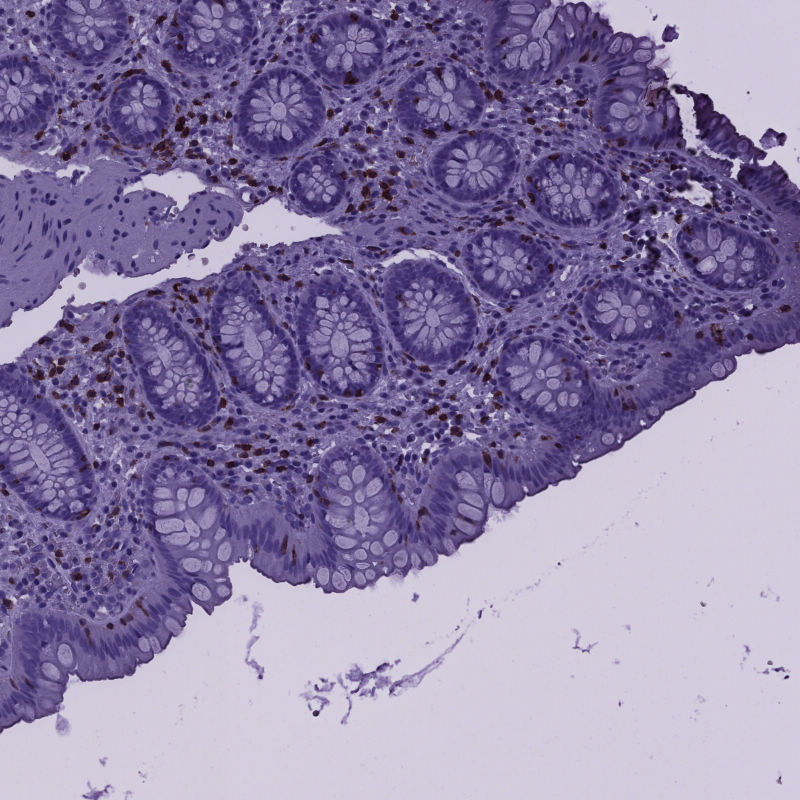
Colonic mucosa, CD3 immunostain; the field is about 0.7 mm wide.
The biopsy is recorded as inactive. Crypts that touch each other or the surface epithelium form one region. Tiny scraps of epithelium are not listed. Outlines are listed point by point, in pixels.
Epithelium:
(12, 54) (0, 59) (0, 134) (28, 136) (44, 127) (52, 115) (54, 83) (42, 64) (27, 55)
(799, 186) (777, 161) (762, 164) (766, 152) (708, 95) (669, 87) (656, 62) (660, 46) (646, 35) (615, 30) (599, 7) (584, 0) (440, 0) (484, 20) (487, 59) (501, 79) (539, 81) (572, 64) (592, 70) (599, 83) (595, 124) (619, 147) (675, 145) (683, 124) (672, 93) (688, 95) (701, 138) (722, 156) (701, 151) (698, 159) (728, 177) (740, 161) (738, 182) (773, 215) (788, 245) (790, 277) (779, 302) (742, 321) (694, 329) (666, 299) (635, 281) (613, 276) (596, 283) (583, 304) (589, 326) (609, 343) (646, 344) (653, 354) (634, 384) (600, 384) (551, 338) (506, 345) (498, 382) (539, 426) (539, 439) (517, 452) (444, 448) (414, 506) (403, 500) (380, 458) (356, 440) (340, 442) (320, 459) (312, 491) (316, 523) (302, 534) (269, 503) (230, 506) (185, 460) (171, 454) (154, 459) (143, 472) (141, 496) (157, 578) (116, 621) (91, 622) (56, 610) (20, 614) (9, 669) (0, 678) (0, 733) (55, 713) (71, 677) (91, 682) (133, 674) (182, 632) (195, 607) (212, 611) (230, 598) (233, 565) (247, 562) (272, 581) (337, 594) (422, 570) (477, 539) (494, 513) (571, 479) (701, 388) (730, 376) (739, 358) (799, 344)
(55, 1) (49, 31) (59, 51) (72, 62) (91, 66) (106, 61) (127, 40) (131, 19) (123, 0)
(146, 73) (125, 79) (115, 89) (107, 106) (109, 119) (118, 135) (135, 147) (148, 145) (161, 137) (172, 114) (172, 100) (165, 85)
(188, 0) (166, 29) (164, 51) (189, 73) (210, 73) (226, 67) (248, 48) (255, 35) (250, 6) (246, 0)
(293, 68) (269, 69) (248, 86) (239, 101) (237, 133) (258, 154) (293, 153) (312, 142) (322, 129) (325, 102) (314, 83)
(323, 17) (311, 31) (305, 46) (314, 68) (336, 85) (355, 86) (368, 82) (385, 59) (385, 35) (381, 27) (356, 12) (344, 11)
(455, 65) (426, 66) (399, 87) (393, 111) (404, 130) (435, 139) (479, 119) (485, 107) (483, 90)
(332, 154) (321, 153) (307, 159) (292, 173) (291, 190) (302, 209) (309, 214) (326, 215) (345, 197) (346, 172)
(506, 139) (477, 130) (446, 142) (431, 160) (431, 176) (444, 194) (458, 202) (491, 199) (511, 182) (518, 166)
(465, 244) (464, 267) (480, 290) (494, 300) (524, 300) (540, 292) (552, 275) (553, 263) (548, 253) (518, 231) (483, 230)
(529, 173) (526, 194) (541, 218) (561, 229) (578, 231) (600, 224) (620, 205) (617, 181) (586, 157) (554, 153) (542, 158)
(676, 237) (690, 273) (721, 292) (748, 292) (779, 271) (779, 258) (765, 241) (719, 220) (693, 218)
(0, 366) (0, 475) (31, 511) (80, 527) (99, 494) (82, 443) (59, 408)
(140, 301) (126, 311) (123, 332) (144, 396) (169, 423) (185, 430) (200, 427) (215, 414) (218, 402) (208, 361) (163, 307)
(234, 277) (214, 298) (212, 341) (232, 385) (259, 407) (275, 410) (298, 390) (297, 354) (254, 284)
(322, 274) (308, 286) (296, 315) (305, 366) (317, 386) (330, 395) (344, 399) (367, 395) (378, 386) (384, 372) (383, 341) (376, 316) (363, 294) (345, 276)
(395, 265) (387, 273) (383, 300) (388, 323) (401, 348) (429, 364) (459, 359) (470, 348) (477, 326) (473, 303) (462, 282) (427, 259)
Epithelium makes up about 50% of the tissue, in 18 regions, 5 cut by the border.